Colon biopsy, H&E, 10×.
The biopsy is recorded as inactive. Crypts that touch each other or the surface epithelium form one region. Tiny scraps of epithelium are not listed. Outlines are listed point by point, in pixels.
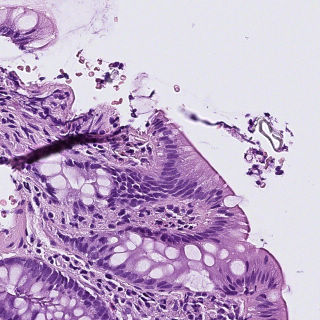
Epithelium:
0,7 0,35 7,37 24,54 35,55 57,42 57,23 45,10 30,9 25,5
28,156 34,178 52,202 77,214 89,215 115,206 143,208 167,200 188,202 203,213 202,223 184,233 128,226 69,239 69,247 96,267 136,286 163,292 182,291 186,276 204,273 217,292 230,297 246,294 247,319 289,319 283,297 287,284 278,261 248,241 250,224 237,203 227,204 236,196 163,112 158,111 148,124 154,159 146,168 112,167 62,141
0,260 1,319 114,319 99,297 47,263 28,256
Epithelium makes up about 50% of the tissue, in 3 regions, 3 cut by the border.